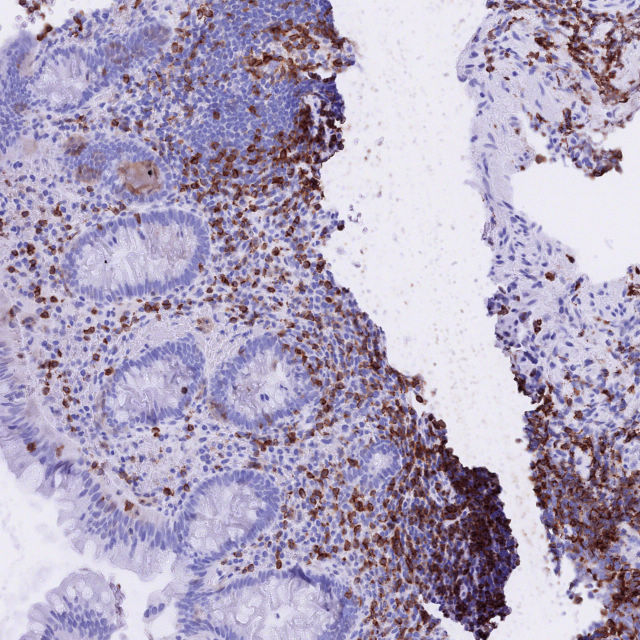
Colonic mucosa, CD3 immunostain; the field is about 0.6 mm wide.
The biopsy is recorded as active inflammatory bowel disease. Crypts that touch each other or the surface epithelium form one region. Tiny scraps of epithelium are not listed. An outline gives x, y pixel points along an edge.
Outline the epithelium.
171,31 151,24 98,47 56,48 37,63 32,35 10,40 0,51 0,160 34,151 33,115 71,115 137,65 161,55
53,155 68,178 97,184 132,205 161,201 179,185 165,157 128,139 75,137
208,228 200,218 177,209 113,219 72,245 62,262 62,277 74,292 100,304 182,289 205,268 210,256
0,285 4,458 18,478 39,467 36,489 44,498 60,493 55,500 67,508 58,510 56,522 70,522 63,534 76,551 83,553 92,541 96,559 132,571 142,581 161,573 161,565 175,555 174,579 149,596 143,621 151,623 172,604 175,629 183,638 264,639 268,615 289,606 292,614 281,627 268,628 268,639 346,639 357,623 361,600 342,580 292,567 225,584 211,581 222,559 246,547 275,521 281,495 268,476 236,469 210,477 176,516 142,512 117,498 73,456 36,403 30,378 17,356 10,303
200,339 192,334 171,338 113,370 97,400 99,417 109,433 118,436 156,426 187,410 204,379 206,356
282,335 256,337 219,366 208,398 217,419 262,431 299,414 316,397 318,368
394,444 389,441 373,442 359,453 355,467 355,478 359,485 376,487 398,471 400,452
121,594 95,572 75,573 28,612 28,629 19,639 110,639 125,625
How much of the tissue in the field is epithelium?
About 25%.